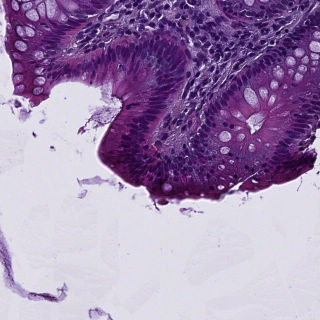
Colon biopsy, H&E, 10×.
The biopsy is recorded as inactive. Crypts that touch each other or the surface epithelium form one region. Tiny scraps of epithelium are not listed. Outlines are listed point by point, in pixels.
Epithelium:
(3, 0) (16, 93) (40, 102) (63, 83) (109, 88) (120, 107) (99, 156) (153, 197) (218, 198) (239, 184) (256, 191) (313, 166) (319, 7) (215, 96) (190, 141) (161, 152) (155, 131) (190, 64) (177, 41) (156, 32) (75, 55) (75, 34) (114, 0)
(214, 3) (222, 13) (233, 20) (252, 21) (272, 19) (283, 14) (299, 0) (214, 0)
Epithelium makes up about 65% of the tissue, in 2 regions, 2 cut by the border.